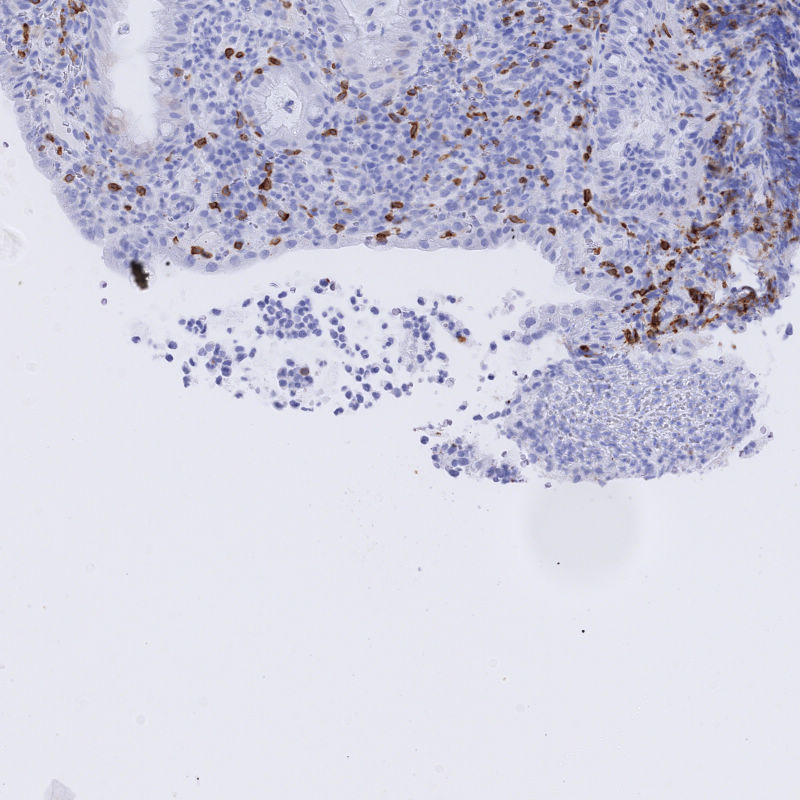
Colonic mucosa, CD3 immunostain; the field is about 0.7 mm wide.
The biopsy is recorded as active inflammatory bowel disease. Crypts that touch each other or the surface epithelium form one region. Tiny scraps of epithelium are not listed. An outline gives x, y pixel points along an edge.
Epithelium:
(0, 39) (0, 85) (7, 98) (13, 102) (17, 126) (36, 168) (51, 181) (51, 192) (55, 195) (60, 207) (64, 208) (64, 212) (77, 225) (82, 235) (91, 243) (102, 247) (101, 258) (105, 265) (129, 278) (128, 264) (134, 258) (150, 263) (159, 259) (162, 263) (195, 271) (223, 271) (225, 273) (246, 268) (260, 260) (276, 258) (285, 252) (296, 249) (340, 248) (364, 244) (373, 249) (398, 247) (434, 251) (441, 248) (495, 249) (503, 244) (512, 247) (517, 241) (524, 241) (534, 250) (538, 247) (541, 256) (555, 265) (554, 275) (556, 277) (561, 276) (568, 284) (573, 284) (578, 293) (592, 297) (571, 304) (546, 304) (541, 306) (537, 312) (533, 310) (527, 312) (519, 320) (519, 325) (524, 333) (510, 332) (508, 334) (510, 340) (521, 346) (528, 346) (548, 335) (561, 336) (575, 325) (575, 320) (581, 315) (612, 311) (621, 306) (628, 298) (628, 290) (611, 280) (605, 274) (596, 273) (583, 258) (581, 249) (566, 234) (551, 226) (544, 227) (529, 221) (507, 221) (498, 226) (479, 228) (462, 237) (429, 232) (405, 239) (370, 233) (360, 233) (351, 237) (332, 233) (292, 236) (274, 244) (265, 251) (259, 251) (252, 255) (227, 256) (220, 259) (193, 253) (176, 230) (163, 225) (125, 229) (111, 233) (97, 221) (89, 219) (78, 210) (77, 189) (62, 179) (54, 170) (35, 124) (28, 114) (29, 109) (24, 96) (24, 88) (30, 75) (15, 56) (8, 53)
(211, 0) (156, 0) (162, 6) (151, 12) (156, 33) (145, 51) (147, 55) (156, 56) (148, 61) (149, 81) (158, 88) (152, 94) (155, 127) (153, 135) (142, 141) (131, 112) (115, 103) (114, 83) (108, 77) (119, 60) (112, 46) (112, 25) (124, 18) (122, 10) (127, 7) (127, 1) (90, 0) (84, 59) (88, 76) (85, 101) (93, 113) (96, 134) (124, 166) (142, 169) (181, 143) (190, 130) (185, 114) (188, 82) (182, 60) (194, 21)
(271, 56) (242, 89) (239, 109) (269, 146) (300, 150) (330, 115) (333, 99) (313, 72)
(319, 0) (336, 62) (350, 82) (377, 91) (409, 71) (425, 33) (429, 0)
(621, 0) (601, 57) (596, 185) (607, 208) (653, 215) (684, 200) (704, 101) (669, 32) (664, 0)
Epithelium makes up about 25% of the tissue, in 5 regions, 4 cut by the border.